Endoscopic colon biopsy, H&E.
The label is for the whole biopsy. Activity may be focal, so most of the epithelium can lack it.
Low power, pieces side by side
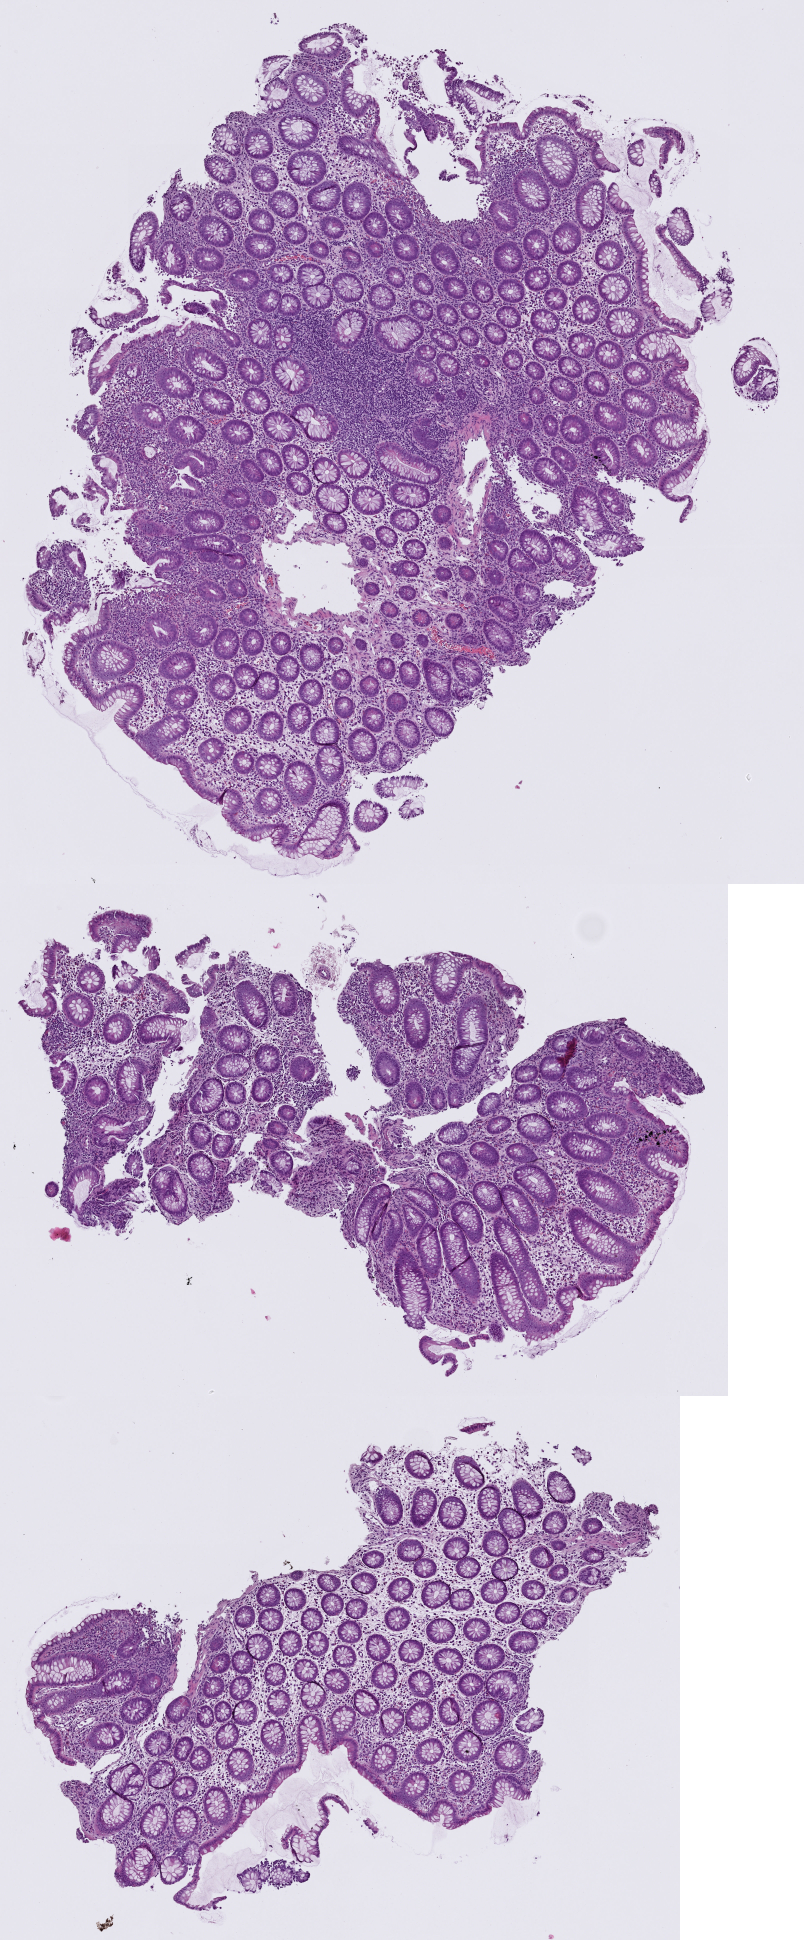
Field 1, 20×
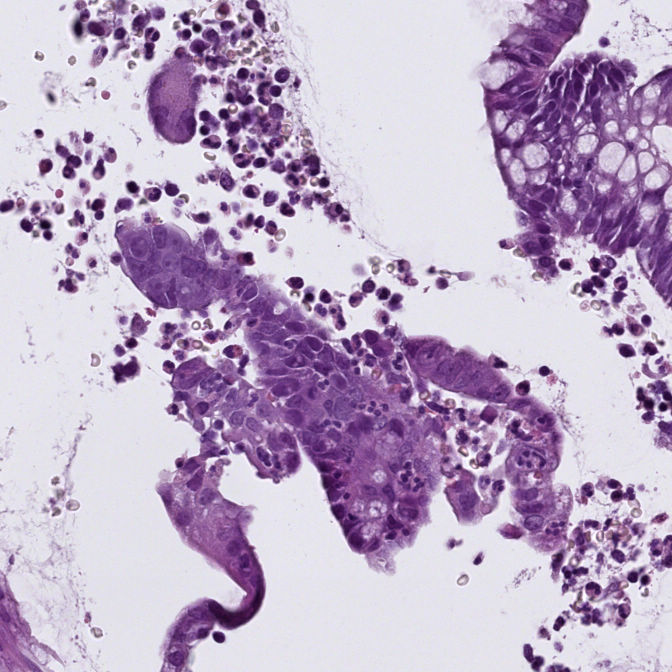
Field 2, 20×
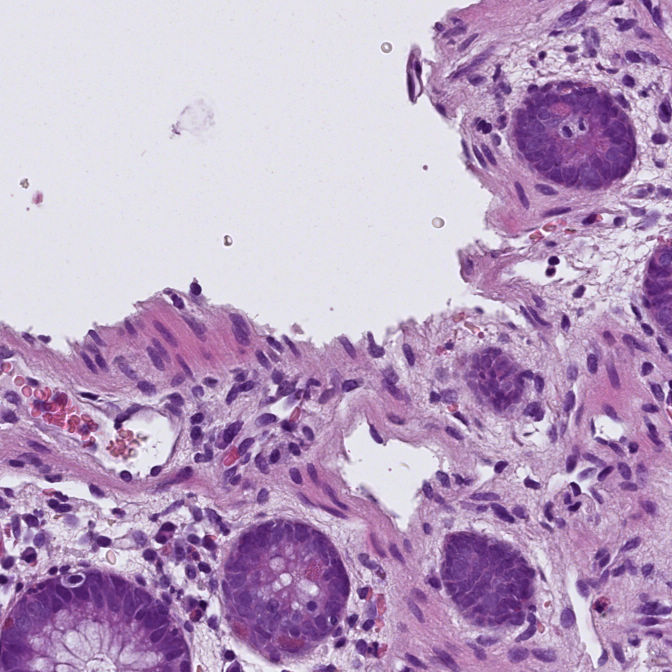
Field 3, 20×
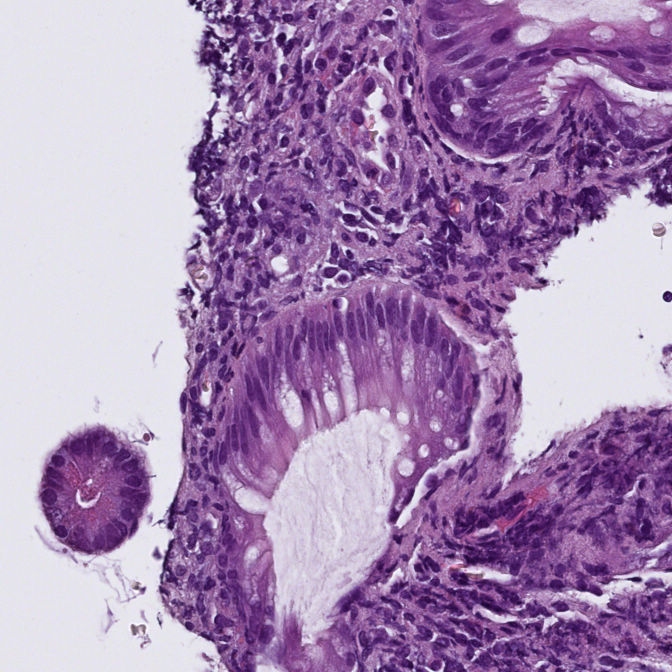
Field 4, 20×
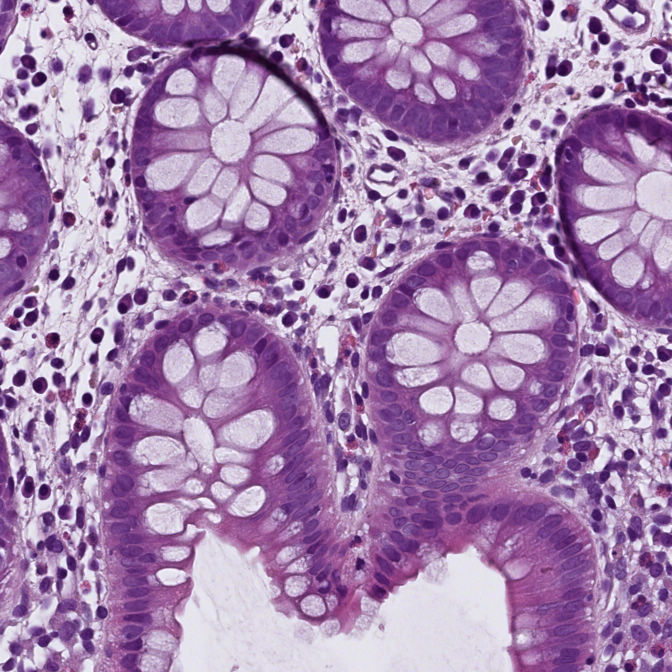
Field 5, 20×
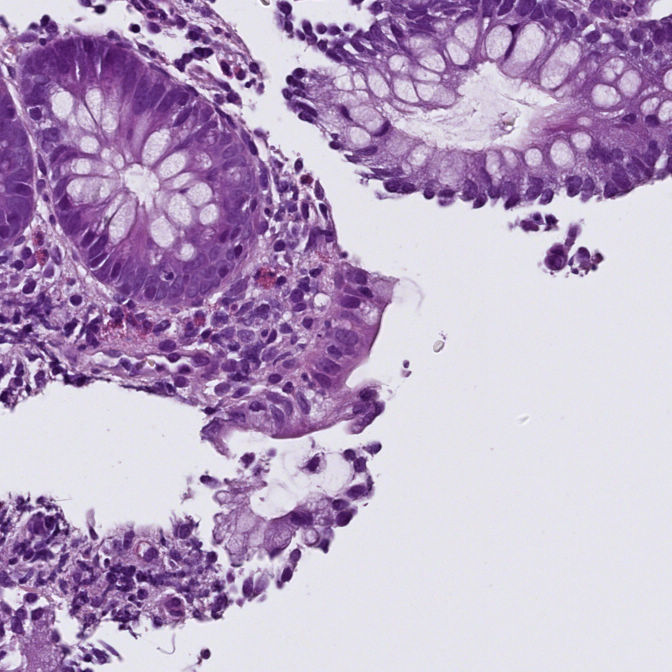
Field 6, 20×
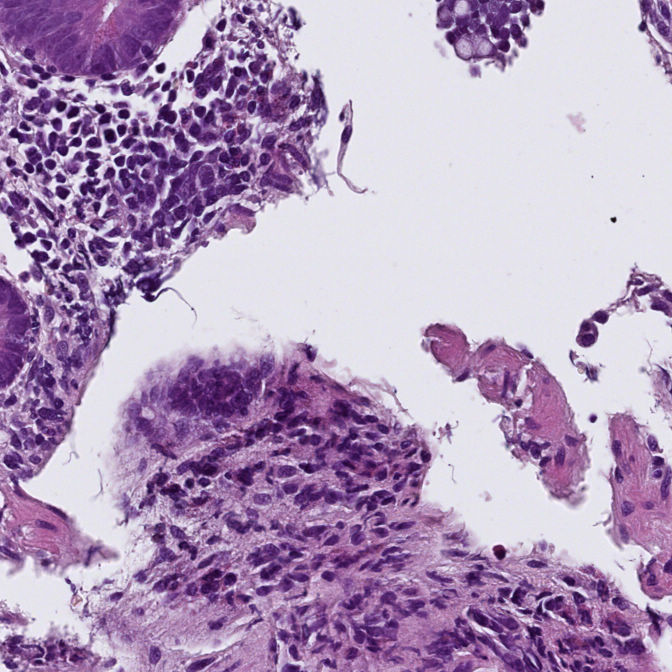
Inflammatory bowel disease, active.